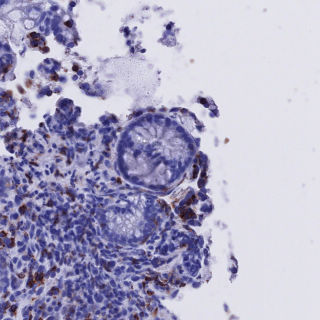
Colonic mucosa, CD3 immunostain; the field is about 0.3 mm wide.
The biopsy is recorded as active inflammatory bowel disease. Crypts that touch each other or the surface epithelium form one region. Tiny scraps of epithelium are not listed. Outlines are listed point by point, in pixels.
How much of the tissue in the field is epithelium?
About 20%.
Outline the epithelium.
(0, 0) (0, 54) (23, 58) (28, 51) (47, 55) (51, 51) (50, 36) (66, 50) (82, 41) (71, 5) (63, 7) (54, 0)
(161, 113) (132, 119) (121, 135) (116, 165) (135, 190) (122, 192) (98, 212) (101, 231) (112, 243) (137, 246) (153, 236) (162, 216) (157, 195) (185, 181) (199, 151) (187, 129)